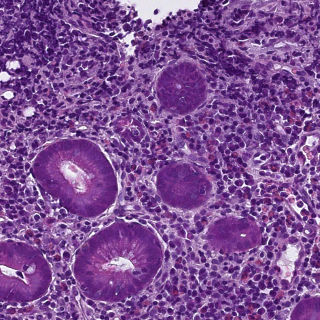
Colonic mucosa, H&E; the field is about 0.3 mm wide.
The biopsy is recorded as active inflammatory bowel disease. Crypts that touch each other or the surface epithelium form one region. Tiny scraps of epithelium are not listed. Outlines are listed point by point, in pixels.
Epithelium makes up about 20% of the tissue, in 7 regions, 2 cut by the border.
Epithelium:
190,62 171,65 157,82 157,95 162,106 180,115 196,109 207,95 205,79 197,66
0,243 0,300 24,304 44,295 52,272 41,254 21,242
53,143 34,163 33,173 41,186 68,211 80,217 96,217 107,210 119,188 114,170 100,149 81,139
152,231 134,222 120,222 87,242 74,264 83,291 111,303 140,293 163,261 160,242
162,170 157,177 157,190 170,205 180,209 194,209 204,204 210,196 210,181 194,167 177,163
207,234 212,247 228,253 243,252 258,244 261,236 256,224 249,219 236,217 219,220
319,297 311,297 303,300 294,309 291,319 319,319